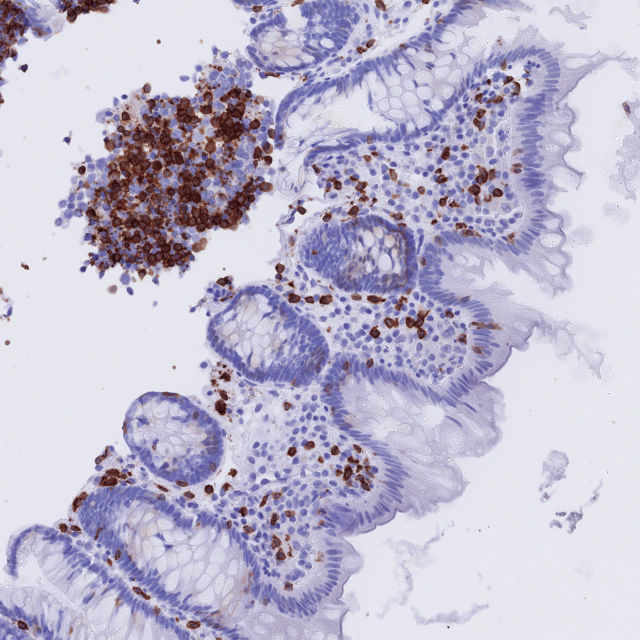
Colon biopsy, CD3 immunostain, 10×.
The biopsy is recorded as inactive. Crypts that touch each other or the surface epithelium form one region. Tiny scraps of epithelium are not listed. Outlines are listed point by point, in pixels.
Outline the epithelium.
(7, 0) (21, 12) (36, 36) (47, 38) (57, 32) (63, 24) (55, 14) (55, 11) (61, 7) (60, 0) (48, 0) (51, 2) (51, 8) (36, 0)
(522, 0) (456, 0) (428, 29) (342, 75) (296, 87) (277, 108) (274, 148) (293, 148) (309, 166) (360, 146) (412, 143) (433, 131) (490, 71) (524, 64) (533, 79) (512, 115) (510, 170) (522, 208) (514, 231) (493, 238) (445, 230) (420, 257) (407, 228) (375, 214) (319, 222) (301, 234) (297, 252) (305, 266) (345, 292) (400, 294) (417, 282) (427, 296) (466, 316) (469, 354) (446, 382) (428, 384) (353, 354) (338, 358) (321, 381) (329, 359) (324, 335) (264, 285) (241, 288) (208, 321) (210, 348) (248, 379) (297, 388) (320, 380) (335, 428) (376, 462) (368, 497) (314, 511) (311, 578) (280, 587) (230, 521) (204, 509) (185, 513) (146, 488) (108, 485) (75, 502) (86, 534) (120, 570) (225, 639) (351, 639) (342, 626) (359, 606) (344, 587) (364, 560) (346, 539) (370, 533) (398, 513) (420, 519) (450, 504) (468, 485) (455, 459) (481, 457) (502, 438) (505, 404) (490, 381) (514, 350) (528, 346) (545, 318) (512, 300) (500, 284) (482, 287) (476, 278) (484, 279) (485, 267) (499, 260) (545, 290) (563, 289) (572, 257) (563, 248) (568, 219) (550, 208) (563, 191) (555, 176) (565, 170) (578, 185) (585, 178) (565, 158) (581, 148) (572, 130) (579, 113) (568, 98) (610, 60) (599, 50) (566, 53) (531, 26) (510, 41) (499, 36) (487, 55) (485, 47) (464, 50) (474, 39) (464, 30) (477, 27) (487, 9) (529, 11); excluding (393, 124) (392, 126) (386, 125) (384, 128) (373, 126) (369, 130) (363, 131) (355, 127) (331, 127) (326, 123) (305, 135) (294, 137) (287, 133) (293, 115) (296, 114) (302, 120) (306, 120) (313, 115) (316, 108) (325, 108) (336, 99) (348, 98) (357, 88) (364, 87) (366, 88) (366, 103) (369, 110) (384, 121)
(357, 8) (347, 0) (313, 0) (300, 8) (304, 23) (296, 28) (282, 13) (269, 16) (251, 30) (246, 52) (270, 77) (314, 68) (348, 43) (361, 19)
(134, 399) (124, 416) (123, 439) (153, 474) (181, 487) (200, 485) (215, 474) (225, 456) (226, 433) (215, 417) (176, 392) (153, 390)
(12, 539) (8, 575) (17, 580) (32, 555) (64, 599) (30, 586) (0, 587) (0, 639) (196, 639) (54, 528) (35, 524)
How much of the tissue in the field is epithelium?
About 50%.